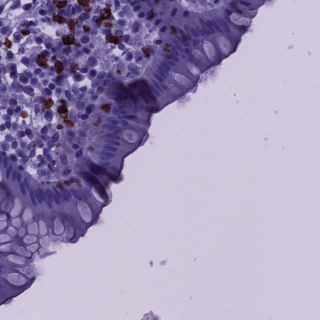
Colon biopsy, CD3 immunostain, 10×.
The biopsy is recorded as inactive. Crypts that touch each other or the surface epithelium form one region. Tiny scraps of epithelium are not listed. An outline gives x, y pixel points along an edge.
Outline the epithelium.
(274, 0) (223, 0) (210, 15) (196, 15) (177, 0) (126, 0) (152, 24) (159, 49) (141, 79) (105, 92) (86, 129) (89, 153) (78, 173) (43, 185) (0, 150) (1, 305) (40, 274) (35, 262) (52, 247) (77, 241) (99, 221) (125, 160) (146, 141) (153, 116) (192, 92) (234, 53) (258, 10)
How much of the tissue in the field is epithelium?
About 50%.